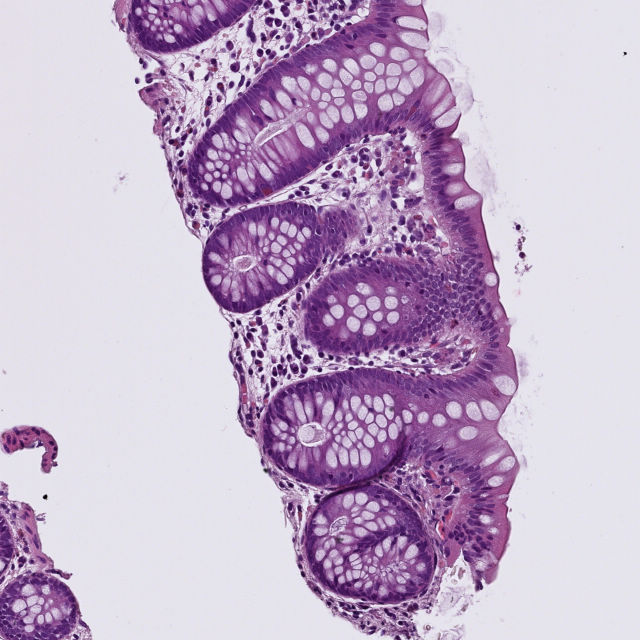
Colonic mucosa, H&E; the field is about 0.6 mm wide.
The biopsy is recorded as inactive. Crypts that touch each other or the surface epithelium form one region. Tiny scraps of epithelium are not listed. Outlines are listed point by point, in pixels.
Epithelium:
128,22 142,47 170,55 234,25 257,0 130,0
424,0 369,0 362,20 271,67 203,135 186,168 196,196 232,207 298,182 362,138 409,131 420,144 426,203 448,250 330,275 308,298 303,330 340,355 468,338 473,359 451,374 363,367 305,379 275,396 260,426 274,465 332,489 304,528 311,572 338,595 381,605 423,592 436,553 417,512 380,480 408,464 450,475 461,494 443,531 446,567 462,560 476,582 491,583 520,470 500,433 520,380 484,200 454,136 456,95 407,40 429,40
359,214 350,207 294,201 237,213 216,229 204,248 205,284 228,311 245,314 261,308 355,238 362,227
0,511 0,578 1,578 9,568 14,557 15,546 13,542 12,531 8,522
76,597 56,578 42,573 20,577 0,595 0,635 5,639 63,639 80,616
Epithelium makes up about 65% of the tissue, in 5 regions, 4 cut by the border.